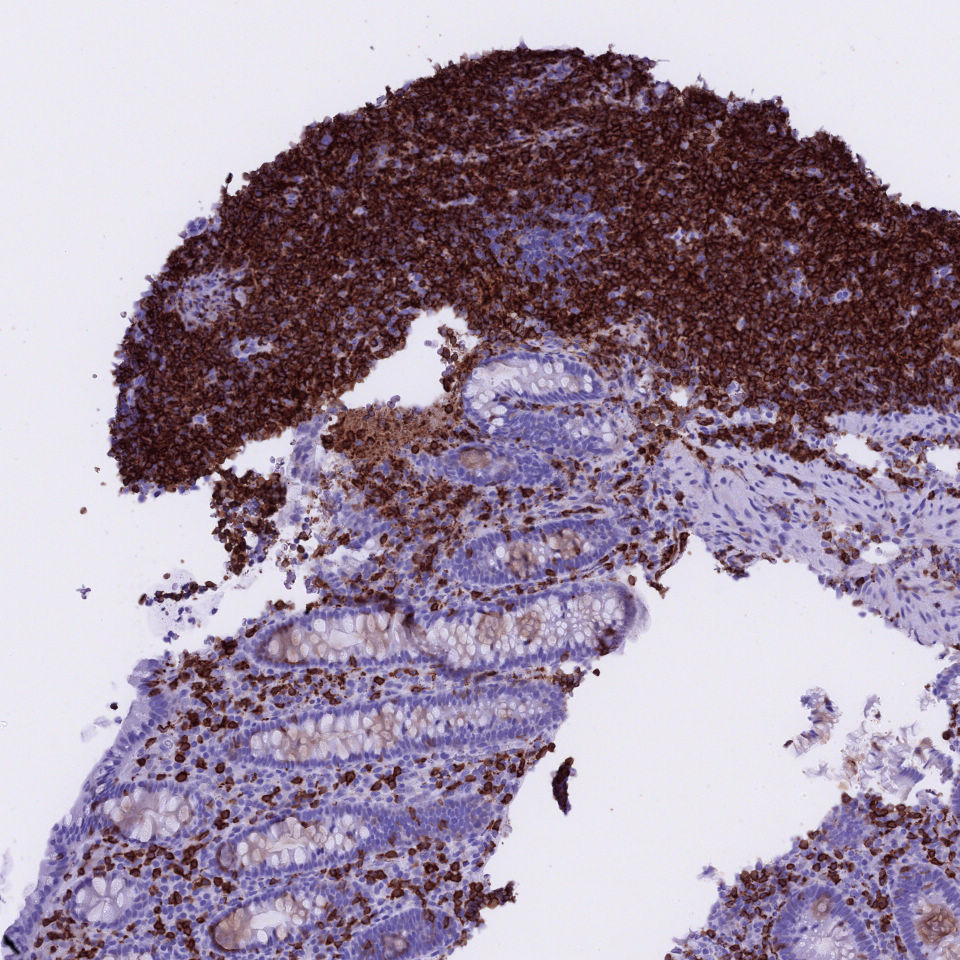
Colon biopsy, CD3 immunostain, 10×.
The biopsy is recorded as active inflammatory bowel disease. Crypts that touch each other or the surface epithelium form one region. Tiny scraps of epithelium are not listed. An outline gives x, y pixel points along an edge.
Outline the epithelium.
(463, 383) (465, 412) (500, 442) (528, 441) (574, 457) (609, 457) (623, 449) (623, 428) (601, 411) (536, 414) (513, 405) (516, 399) (539, 404) (597, 400) (603, 385) (580, 363) (508, 351) (482, 357)
(322, 414) (302, 421) (294, 429) (295, 438) (286, 475) (294, 481) (310, 484) (319, 479) (319, 470) (313, 456) (320, 433) (326, 426) (326, 418)
(441, 461) (444, 474) (478, 487) (535, 485) (550, 474) (537, 455) (480, 444) (451, 450)
(637, 601) (620, 582) (593, 580) (444, 610) (395, 600) (326, 607) (272, 626) (252, 642) (251, 653) (258, 663) (284, 670) (409, 665) (468, 680) (605, 656) (632, 630)
(400, 532) (389, 522) (375, 525) (344, 547) (343, 555) (317, 560) (314, 570) (328, 585) (338, 587) (374, 554) (397, 546) (401, 541)
(623, 530) (600, 517) (488, 532) (461, 548) (451, 567) (460, 579) (487, 586) (568, 574) (602, 559)
(168, 659) (143, 658) (127, 678) (135, 689) (135, 698) (68, 815) (53, 826) (36, 884) (2, 937) (2, 959) (27, 959) (51, 901) (84, 842) (104, 837) (139, 847) (177, 845) (196, 839) (207, 828) (212, 806) (198, 786) (165, 778) (126, 781) (122, 777) (137, 749) (164, 728) (179, 705) (174, 690) (165, 685)
(565, 695) (544, 681) (400, 694) (261, 723) (227, 738) (222, 750) (236, 765) (336, 769) (412, 753) (526, 742) (563, 721)
(820, 688) (809, 689) (799, 699) (801, 705) (810, 710) (807, 719) (811, 722) (811, 727) (802, 731) (794, 739) (791, 738) (784, 742) (784, 748) (792, 746) (798, 756) (817, 743) (825, 744) (830, 739) (831, 730) (841, 715) (838, 707)
(904, 726) (899, 728) (900, 738) (897, 735) (894, 736) (890, 730) (885, 732) (884, 735) (880, 733) (871, 737) (872, 750) (869, 752) (872, 755) (870, 759) (878, 763) (872, 768) (882, 768) (887, 777) (900, 787) (904, 787) (901, 791) (901, 802) (903, 803) (923, 778) (922, 772) (907, 764) (906, 757) (903, 755) (904, 752) (909, 753) (912, 748) (907, 743) (907, 728)
(924, 738) (914, 750) (914, 753) (924, 764) (922, 768) (930, 768) (932, 765) (934, 765) (940, 770) (939, 774) (941, 781) (944, 782) (947, 780) (952, 780) (954, 771) (952, 768) (951, 757) (946, 756) (940, 750) (935, 749) (931, 745) (929, 738)
(959, 662) (944, 670) (934, 685) (933, 693) (948, 705) (959, 702)
(147, 890) (115, 868) (99, 870) (73, 887) (67, 897) (67, 910) (85, 927) (117, 930) (143, 914) (149, 904)
(356, 893) (346, 883) (318, 879) (272, 888) (229, 907) (210, 924) (207, 936) (213, 949) (227, 955) (290, 946) (336, 919)
(496, 811) (477, 794) (400, 808) (341, 801) (289, 809) (225, 840) (210, 865) (232, 879) (308, 872) (424, 840) (463, 839) (482, 830)
(774, 922) (773, 945) (782, 959) (882, 959) (862, 921) (827, 886) (798, 891)
(833, 806) (828, 815) (821, 821) (821, 828) (827, 840) (836, 844) (857, 840) (862, 833) (862, 826) (856, 813) (847, 806)
(905, 868) (898, 877) (893, 903) (896, 921) (913, 959) (959, 959) (959, 891) (941, 872) (929, 866)
(94, 959) (163, 959) (152, 946) (134, 942) (115, 945) (104, 950)
(458, 925) (443, 911) (413, 908) (359, 932) (350, 944) (350, 958) (413, 959) (424, 956) (454, 937)
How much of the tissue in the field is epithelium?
About 20%.